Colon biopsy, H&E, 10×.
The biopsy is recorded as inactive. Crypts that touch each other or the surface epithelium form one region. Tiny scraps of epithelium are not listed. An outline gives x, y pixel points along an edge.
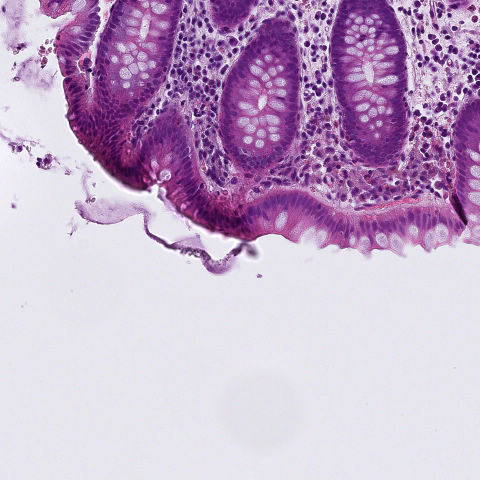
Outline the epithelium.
38,0 42,11 53,18 72,16 54,48 67,119 80,143 123,185 140,191 156,185 176,211 197,226 249,241 278,235 297,242 311,233 322,245 364,254 394,252 406,245 430,251 457,239 479,242 479,99 468,103 455,123 456,178 446,205 399,206 366,214 335,209 300,190 273,191 252,200 218,197 201,175 191,133 179,113 160,117 142,142 130,140 132,119 166,79 184,0 117,0 97,44 92,96 79,62 100,26 100,0
210,14 216,24 230,28 249,15 257,0 209,0
282,19 265,20 222,92 220,137 233,165 247,178 278,164 299,130 301,59 295,30
342,0 330,63 345,138 366,165 392,166 409,126 406,39 387,0
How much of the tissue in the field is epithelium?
About 55%.